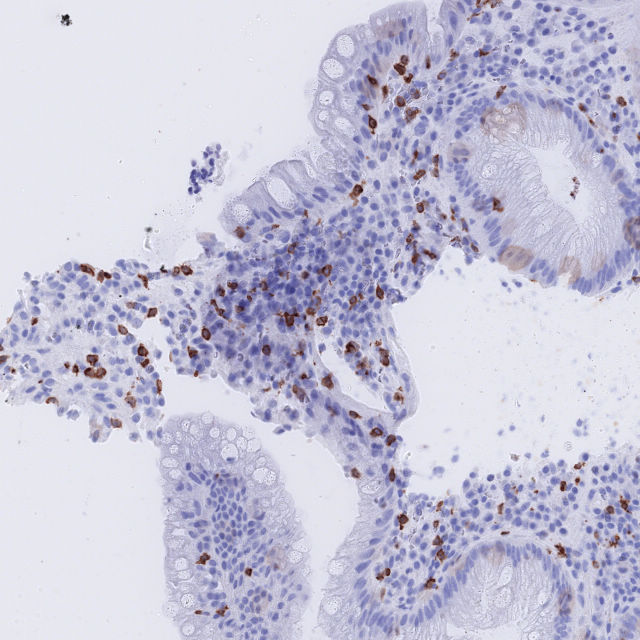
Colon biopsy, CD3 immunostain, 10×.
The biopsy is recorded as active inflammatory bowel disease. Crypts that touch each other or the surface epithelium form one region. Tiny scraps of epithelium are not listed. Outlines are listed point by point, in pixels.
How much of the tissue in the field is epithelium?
About 45%.
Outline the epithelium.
502,0 441,0 431,17 423,1 403,1 340,31 320,59 310,110 318,156 279,161 230,201 222,214 228,234 246,242 265,227 316,218 350,195 380,148 378,108 390,70 401,62 435,72 468,19
463,102 446,129 444,173 494,262 542,288 566,276 582,296 639,272 639,183 589,120 527,87; excluding 531,148 543,149 556,142 566,143 565,150 582,174 593,198 592,214 582,223 577,223 567,208 549,196 550,192 542,181 541,169
171,417 152,436 166,603 181,639 299,639 312,570 277,463 234,422
307,396 309,439 328,448 344,476 355,481 359,496 355,523 328,561 328,580 321,589 316,626 328,639 481,639 468,632 509,625 518,615 518,626 527,623 520,639 573,639 576,595 570,575 548,550 527,539 477,545 418,605 393,607 372,577 396,509 393,465 325,390
639,603 620,618 615,639 639,639